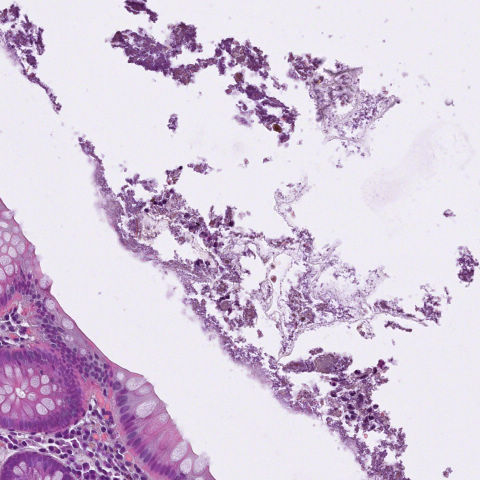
Colonic mucosa, H&E; the field is about 0.4 mm wide.
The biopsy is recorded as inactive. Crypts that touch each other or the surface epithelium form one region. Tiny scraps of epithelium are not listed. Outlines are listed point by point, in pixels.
Epithelium:
0,196 0,313 18,305 33,337 27,345 0,349 0,427 29,434 64,430 97,397 112,407 126,445 158,479 216,479 208,464 199,465 152,384 112,361 63,309 35,248
0,479 74,479 62,463 36,451 14,455 5,463
Epithelium makes up about 25% of the tissue, in 2 regions, 2 cut by the border.